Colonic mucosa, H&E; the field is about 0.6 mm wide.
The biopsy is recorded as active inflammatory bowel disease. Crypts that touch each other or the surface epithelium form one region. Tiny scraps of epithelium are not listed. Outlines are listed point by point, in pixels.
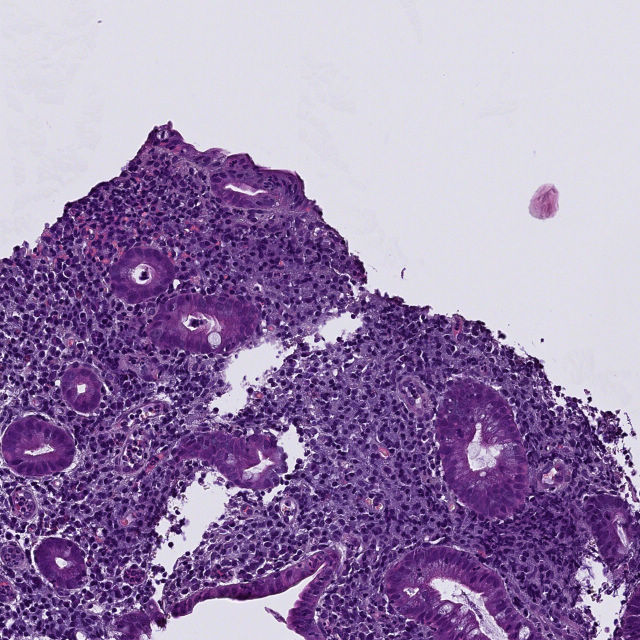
Epithelium makes up about 20% of the tissue, in 12 regions, 4 cut by the border.
Epithelium:
158,249 137,247 127,250 113,265 111,286 118,296 135,303 155,297 168,288 174,279 175,268 170,258
210,177 214,193 227,204 242,209 296,211 308,200 305,186 297,175 286,170 268,170 246,154 228,157
74,367 62,376 61,392 68,404 76,410 92,411 97,407 101,397 102,384 92,370
149,330 153,341 169,349 226,355 248,342 259,322 255,308 240,298 190,293 164,302
460,380 445,395 436,420 444,477 471,508 489,517 502,516 523,500 528,486 522,440 505,401 495,391 475,381
8,429 2,452 8,464 21,475 37,478 55,474 74,459 76,450 71,437 51,423 29,417
178,449 180,457 201,460 237,486 267,491 276,487 288,469 288,457 275,439 261,434 235,437 219,431 194,433 185,437
599,495 587,502 584,516 602,557 614,565 625,556 622,535 625,534 630,543 639,539 639,518 623,499
46,539 35,552 35,562 41,573 60,588 71,590 79,587 87,574 82,551 76,544 64,538
341,557 335,550 325,549 302,563 249,584 205,590 167,609 159,607 154,600 149,599 143,610 130,613 116,624 118,634 115,638 152,639 153,626 163,628 169,616 176,618 187,616 199,603 215,599 241,602 283,593 306,580 304,588 298,594 298,599 289,612 288,625 304,639 324,639 317,627 316,608 324,590 340,566
387,576 391,602 404,615 433,628 440,639 491,639 472,611 442,597 435,587 437,579 476,594 508,639 547,639 515,609 502,581 465,552 447,547 422,548 409,554
639,586 635,590 621,622 623,639 639,639